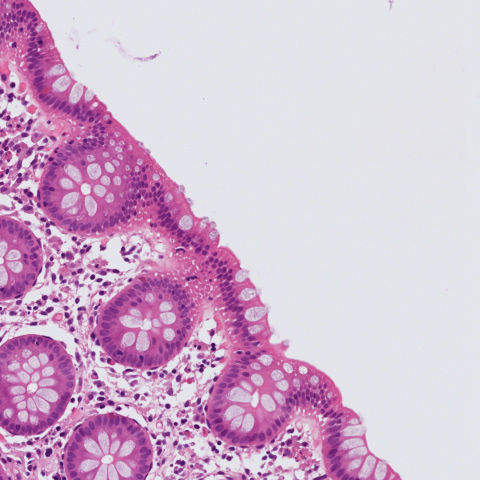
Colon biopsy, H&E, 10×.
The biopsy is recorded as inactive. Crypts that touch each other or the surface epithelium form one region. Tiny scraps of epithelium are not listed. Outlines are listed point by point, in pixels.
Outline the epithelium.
(0, 0) (0, 59) (14, 61) (41, 109) (68, 130) (40, 180) (46, 214) (83, 237) (149, 229) (169, 247) (163, 262) (101, 311) (97, 337) (105, 352) (126, 367) (162, 366) (187, 344) (209, 305) (228, 349) (208, 404) (219, 438) (256, 446) (308, 417) (332, 479) (401, 479) (369, 449) (362, 420) (332, 380) (270, 341) (268, 309) (216, 229) (154, 160) (143, 159) (143, 148) (87, 87) (74, 95) (77, 81) (30, 1)
(7, 216) (0, 216) (0, 302) (28, 292) (35, 285) (44, 260) (41, 243) (34, 233)
(45, 335) (15, 337) (0, 348) (0, 426) (15, 436) (37, 435) (53, 426) (75, 390) (77, 374) (70, 355)
(66, 446) (69, 479) (146, 479) (153, 465) (147, 430) (118, 413) (89, 417)
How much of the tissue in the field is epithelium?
About 60%.